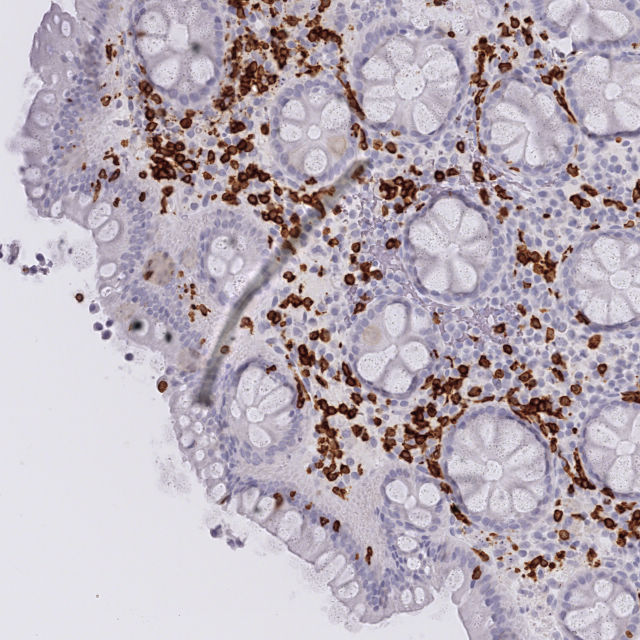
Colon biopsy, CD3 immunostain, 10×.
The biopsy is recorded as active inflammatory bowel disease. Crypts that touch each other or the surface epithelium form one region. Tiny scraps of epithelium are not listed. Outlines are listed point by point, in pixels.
Epithelium makes up about 55% of the tissue, in 9 regions, 7 cut by the border.
Epithelium:
53,3 28,55 42,83 21,128 20,182 40,217 90,233 103,313 122,339 159,353 171,370 172,430 206,498 306,564 311,580 329,589 338,618 381,625 420,613 436,593 456,606 468,639 545,639 527,633 489,559 446,530 453,505 489,534 530,532 557,493 547,439 510,409 484,404 448,429 432,475 387,465 351,505 330,497 296,458 306,451 311,418 278,354 201,320 176,278 189,274 213,309 245,291 264,293 281,270 273,238 237,205 173,221 153,186 100,152 106,48 124,0 73,0 74,15
133,0 126,31 142,79 178,106 206,102 227,63 228,34 212,0
504,0 384,0 388,18 360,39 351,58 351,93 310,77 274,98 266,129 274,161 290,178 321,186 359,155 363,129 420,145 438,141 467,97 467,44 495,29
639,0 527,0 552,40 571,40 565,96 519,69 500,79 478,111 480,145 495,163 546,178 568,165 582,137 639,139
434,191 405,221 405,269 425,297 447,305 482,301 507,262 506,238 486,207 462,190
612,226 585,233 563,262 565,310 592,334 639,329 639,233
391,292 381,294 348,333 340,367 345,377 355,378 369,393 400,404 411,400 432,375 439,360 440,338 423,312 405,296
604,398 582,421 580,459 602,495 639,503 639,398
566,582 558,597 556,623 567,639 639,638 639,596 625,576 590,567